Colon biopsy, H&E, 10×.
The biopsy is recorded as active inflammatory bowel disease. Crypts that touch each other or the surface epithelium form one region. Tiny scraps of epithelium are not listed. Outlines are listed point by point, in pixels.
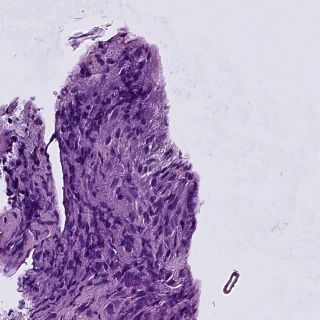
There is no epithelium in this field.